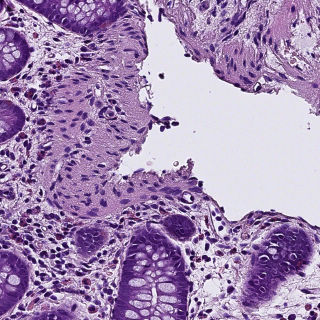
Colonic mucosa, H&E; the field is about 0.3 mm wide.
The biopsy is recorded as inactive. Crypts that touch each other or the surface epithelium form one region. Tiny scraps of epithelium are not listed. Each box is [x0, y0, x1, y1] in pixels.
Epithelium:
[0, 98, 26, 145]
[0, 26, 31, 82]
[15, 0, 127, 37]
[0, 250, 31, 318]
[75, 225, 107, 257]
[111, 225, 189, 319]
[162, 214, 196, 241]
[239, 225, 314, 314]
Epithelium makes up about 20% of the tissue, in 8 regions, 5 cut by the border.